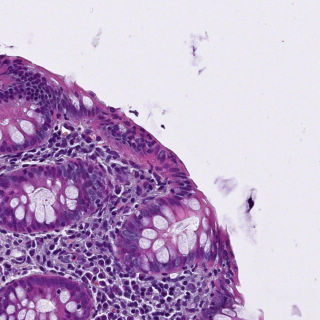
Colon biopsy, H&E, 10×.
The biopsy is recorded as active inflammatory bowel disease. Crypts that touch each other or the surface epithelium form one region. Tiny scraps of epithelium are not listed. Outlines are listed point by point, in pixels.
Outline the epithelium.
0,55 0,155 38,147 58,121 89,124 122,154 151,164 168,192 122,227 117,248 124,265 155,275 215,267 218,278 210,303 196,319 246,319 240,315 245,300 238,290 230,238 178,156 92,91 24,57
105,169 76,159 2,175 0,225 31,234 55,231 96,211 106,197 109,180
0,292 0,319 88,319 94,305 84,286 61,276 33,274
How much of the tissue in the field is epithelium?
About 60%.